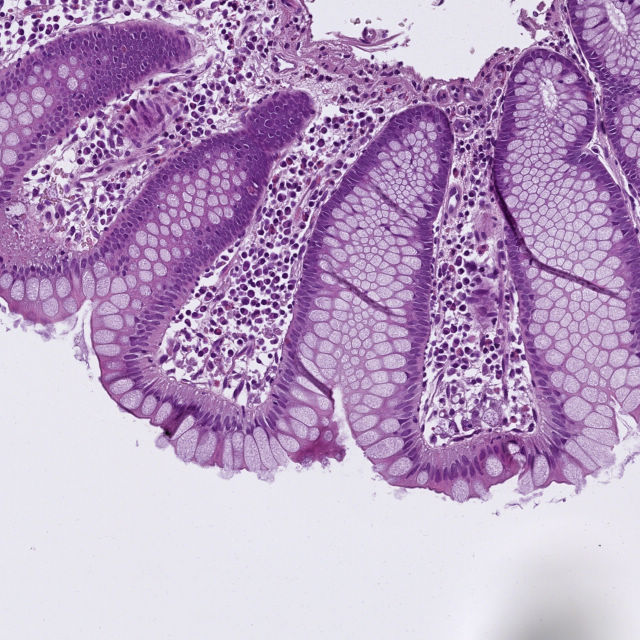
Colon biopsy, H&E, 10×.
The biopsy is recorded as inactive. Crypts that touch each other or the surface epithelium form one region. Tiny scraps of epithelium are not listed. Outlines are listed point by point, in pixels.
Epithelium:
0,69 0,297 44,326 89,301 104,389 172,446 189,437 193,463 245,469 250,442 276,443 304,466 342,455 338,389 352,438 388,483 466,501 514,476 538,490 576,485 611,454 615,405 639,421 638,233 589,148 595,91 571,59 535,48 516,63 489,164 541,420 533,434 430,447 420,423 435,224 454,159 443,111 425,103 394,116 321,208 266,400 246,407 165,376 157,354 200,276 251,224 279,153 314,117 313,100 278,92 239,129 171,157 96,244 68,250 14,233 5,207 82,119 189,61 193,40 157,21 96,24
163,100 150,98 134,105 134,110 123,128 123,134 133,143 139,143 155,132 169,111 168,105
567,0 571,29 601,86 604,130 639,196 639,0
Epithelium makes up about 60% of the tissue, in 3 regions, 2 cut by the border.